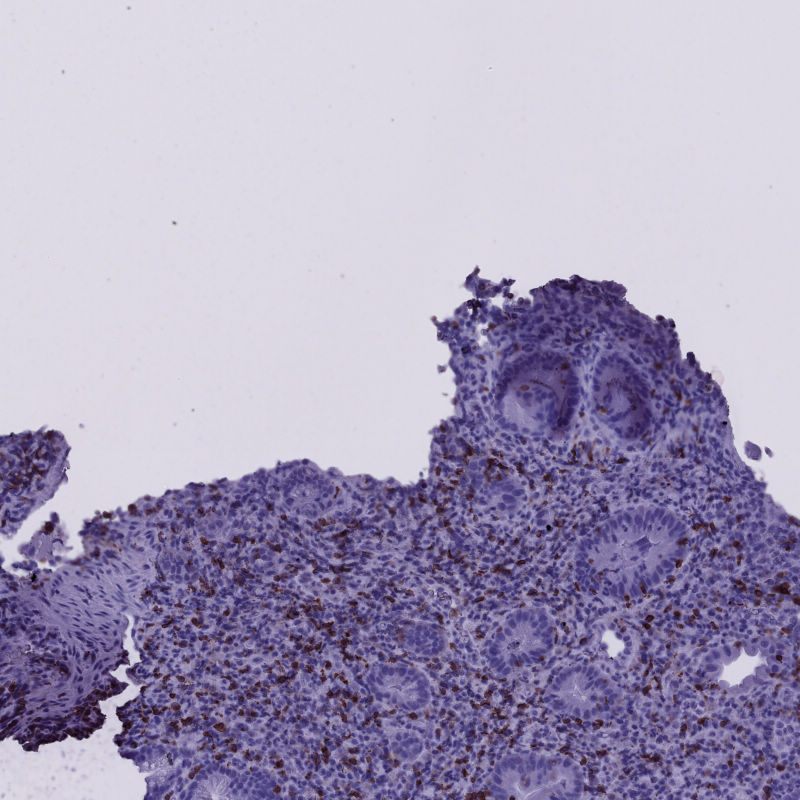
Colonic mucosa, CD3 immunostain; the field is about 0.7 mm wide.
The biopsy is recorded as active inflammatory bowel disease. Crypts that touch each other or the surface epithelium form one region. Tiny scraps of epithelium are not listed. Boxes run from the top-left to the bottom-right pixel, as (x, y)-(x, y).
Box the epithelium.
(493, 351)-(580, 439)
(590, 353)-(654, 438)
(282, 466)-(337, 518)
(574, 506)-(690, 601)
(395, 621)-(448, 656)
(484, 607)-(556, 679)
(696, 636)-(790, 693)
(128, 744)-(183, 799)
(182, 763)-(281, 799)
(365, 664)-(429, 711)
(465, 753)-(584, 799)
(544, 663)-(621, 720)
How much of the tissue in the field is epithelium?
About 15%.